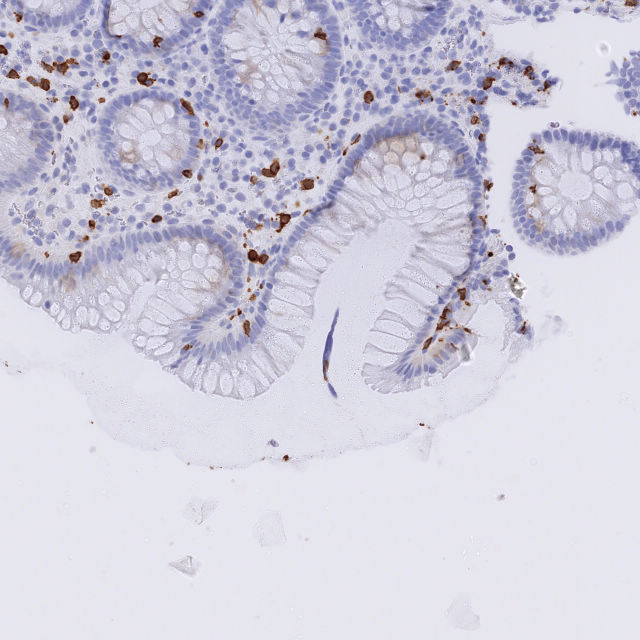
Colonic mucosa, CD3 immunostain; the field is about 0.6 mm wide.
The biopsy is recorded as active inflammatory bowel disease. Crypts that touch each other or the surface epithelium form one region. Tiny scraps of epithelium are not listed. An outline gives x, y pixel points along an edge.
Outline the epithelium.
0,87 0,277 62,329 109,334 122,328 137,353 192,391 241,401 266,392 299,355 276,334 303,349 332,255 382,229 398,233 408,256 380,293 397,300 401,312 383,308 370,331 405,347 364,346 364,354 395,357 388,365 362,365 360,376 372,390 431,386 431,377 445,379 469,361 481,337 469,322 489,301 506,318 502,349 509,348 510,364 534,338 522,314 519,278 509,269 516,254 482,268 490,227 478,159 459,128 427,110 393,116 364,134 288,232 250,315 218,334 214,324 239,303 247,276 239,245 216,228 153,226 65,255 39,252 11,228 8,204 47,168 56,135 36,101
4,1 19,23 33,32 49,34 65,29 82,19 95,0
118,95 103,108 95,132 108,172 121,185 148,193 173,191 189,181 204,148 202,123 191,105 161,89
100,27 108,44 133,57 162,57 202,26 213,0 161,0 146,8 139,7 143,0 100,0
224,0 208,33 209,63 224,105 253,135 288,133 335,93 344,59 339,19 327,0
343,0 362,40 396,52 433,38 452,7 452,0
552,125 533,133 515,162 511,226 529,248 586,254 621,234 638,212 639,147 612,133
639,50 620,66 613,63 610,69 611,83 617,87 618,101 623,105 625,113 639,117
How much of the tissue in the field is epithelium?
About 65%.